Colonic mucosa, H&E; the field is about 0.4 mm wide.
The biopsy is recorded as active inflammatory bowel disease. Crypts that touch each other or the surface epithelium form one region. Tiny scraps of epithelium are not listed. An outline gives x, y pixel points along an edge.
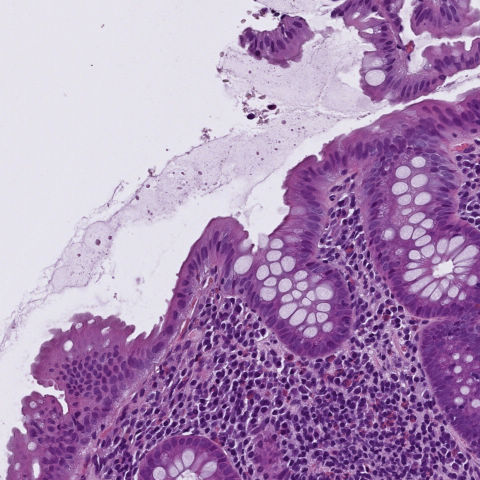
Epithelium:
472,0 411,1 413,32 450,40 427,47 415,70 394,33 402,28 405,0 325,0 336,4 331,16 368,47 359,70 362,90 374,103 394,109 335,138 289,172 287,214 265,239 253,242 230,215 214,219 182,264 163,321 133,338 133,329 118,318 90,313 57,332 41,348 32,373 59,394 34,392 23,400 24,430 16,428 8,444 6,479 79,478 93,433 168,347 212,264 218,266 220,291 240,297 290,350 308,358 338,350 352,331 350,294 342,274 317,257 329,189 349,173 356,177 377,269 410,313 440,319 421,334 420,357 446,419 479,459 479,232 457,217 461,179 453,162 456,142 479,136 479,88 455,100 430,97 448,78 479,67 479,37 469,44 462,39 479,20
313,32 301,16 285,16 273,29 247,29 239,37 239,44 257,60 283,66 299,57
138,477 241,479 226,455 204,437 194,435 174,436 159,445 147,456
Epithelium makes up about 45% of the tissue, in 3 regions, 2 cut by the border.